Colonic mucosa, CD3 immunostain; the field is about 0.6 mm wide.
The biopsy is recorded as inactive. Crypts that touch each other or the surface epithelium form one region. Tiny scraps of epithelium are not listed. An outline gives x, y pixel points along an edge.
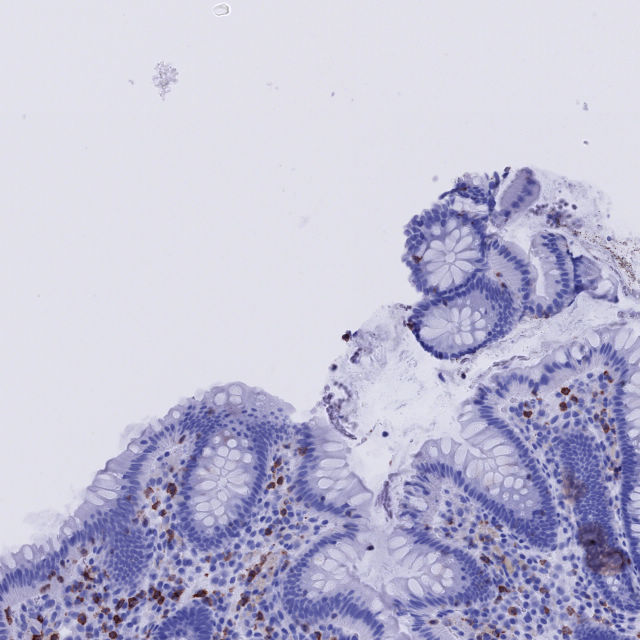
Epithelium makes up about 60% of the tissue, in 5 regions, 4 cut by the border.
Epithelium:
(530, 167) (503, 189) (493, 171) (466, 173) (447, 201) (414, 216) (405, 229) (409, 280) (422, 296) (407, 328) (439, 362) (441, 384) (455, 380) (445, 363) (488, 351) (527, 323) (554, 320) (580, 297) (620, 301) (614, 280) (596, 260) (572, 257) (562, 233) (541, 229) (527, 249) (507, 237) (542, 195)
(639, 335) (625, 321) (614, 321) (568, 341) (548, 340) (536, 363) (509, 367) (479, 381) (458, 409) (462, 440) (426, 441) (411, 464) (381, 489) (371, 489) (352, 469) (351, 447) (339, 423) (330, 425) (319, 417) (294, 421) (294, 408) (265, 390) (242, 382) (215, 383) (202, 397) (190, 398) (139, 430) (96, 474) (81, 506) (57, 533) (1, 558) (0, 639) (12, 639) (12, 605) (59, 584) (85, 556) (98, 563) (118, 592) (142, 583) (153, 541) (140, 516) (141, 496) (153, 462) (164, 451) (189, 449) (177, 516) (190, 543) (211, 551) (248, 524) (261, 502) (273, 448) (287, 441) (296, 447) (295, 498) (333, 520) (333, 530) (312, 544) (284, 578) (280, 601) (291, 618) (312, 625) (334, 622) (361, 639) (455, 639) (434, 613) (484, 600) (493, 581) (473, 555) (434, 533) (440, 491) (455, 488) (534, 548) (554, 550) (560, 518) (551, 487) (501, 407) (512, 397) (540, 395) (596, 368) (607, 369) (615, 380) (620, 507) (639, 580)
(574, 430) (560, 441) (559, 458) (577, 515) (577, 539) (583, 548) (584, 566) (606, 601) (620, 611) (635, 614) (639, 611) (639, 588) (632, 577) (628, 556) (618, 542) (600, 448) (593, 435)
(211, 612) (200, 603) (188, 604) (167, 618) (153, 639) (214, 639) (214, 620)
(574, 628) (574, 639) (633, 639) (607, 627) (597, 626) (589, 618) (580, 619)